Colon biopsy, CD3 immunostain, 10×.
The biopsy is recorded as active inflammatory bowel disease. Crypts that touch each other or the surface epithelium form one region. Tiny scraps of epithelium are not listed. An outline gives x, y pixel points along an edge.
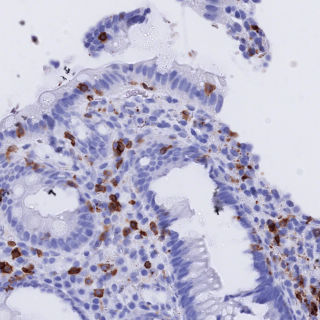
Epithelium:
225,80 176,59 113,60 82,69 46,97 13,109 0,121 0,213 9,229 35,248 73,254 88,245 98,228 86,184 45,161 22,155 23,142 60,135 85,162 95,164 109,156 114,132 111,123 91,109 98,100 140,87 169,93 218,114 227,92; excluding 78,206 73,211 68,210 58,215 48,214 43,216 36,209 34,204 31,207 25,200 28,196 35,195 41,189 47,194 52,195 54,190 58,188 67,195 74,195 77,199
152,9 148,6 106,16 85,33 82,39 84,49 93,59 98,59 103,53 112,56 122,54 132,45 129,31 133,26 137,25 142,33 147,33 152,27
193,4 198,15 212,25 218,25 225,20 226,8 231,0 193,0
138,149 132,186 157,223 183,317 253,316 256,304 266,307 263,319 297,319 250,208 212,157 177,142; excluding 153,183 166,177 175,168 183,169 192,163 203,168 213,185 213,211 219,215 226,209 230,210 232,220 245,231 244,240 248,245 243,254 249,257 250,268 256,274 251,287 222,296 214,294 223,288 223,284 210,265 210,255 203,238 181,236 172,227 183,219 191,220 195,211 187,199 171,205 160,200 152,188
0,279 0,319 26,319 23,319 20,312 13,309 7,302 14,292 20,289 38,290 45,294 50,294 52,292 50,287 40,284 35,280 29,280 19,276
Epithelium makes up about 45% of the tissue, in 5 regions, 4 cut by the border.